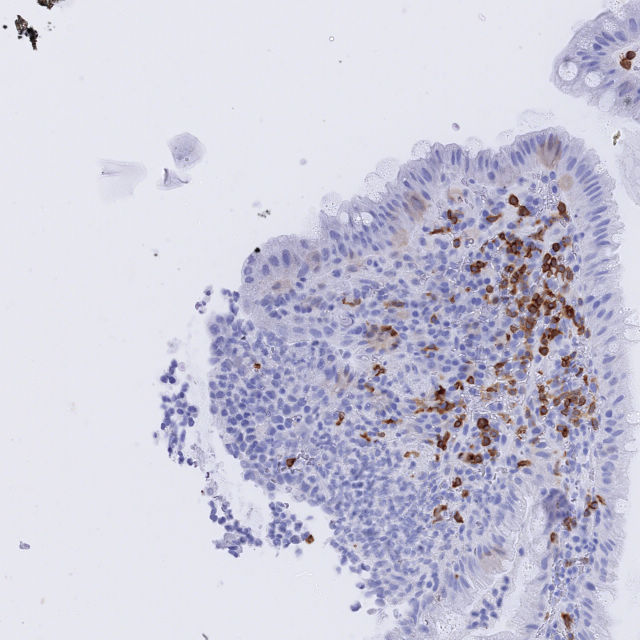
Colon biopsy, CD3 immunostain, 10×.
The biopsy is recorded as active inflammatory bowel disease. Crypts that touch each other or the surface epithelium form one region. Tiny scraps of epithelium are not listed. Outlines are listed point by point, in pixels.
Epithelium makes up about 30% of the tissue, in 3 regions, 3 cut by the border.
Epithelium:
(257, 247) (247, 258) (237, 291) (239, 310) (246, 318) (260, 315) (261, 296) (275, 282) (303, 279) (395, 248) (426, 215) (435, 198) (456, 182) (507, 189) (538, 169) (558, 175) (585, 241) (580, 287) (601, 388) (599, 439) (593, 452) (600, 521) (592, 572) (583, 583) (577, 604) (575, 639) (612, 639) (609, 628) (613, 621) (599, 598) (606, 591) (615, 597) (615, 569) (625, 538) (624, 513) (616, 511) (616, 503) (628, 500) (627, 471) (636, 452) (625, 445) (635, 441) (632, 431) (638, 424) (628, 421) (635, 411) (626, 346) (633, 340) (624, 333) (638, 325) (626, 320) (634, 311) (623, 307) (618, 281) (622, 266) (614, 252) (620, 244) (613, 236) (621, 234) (624, 224) (613, 198) (616, 181) (601, 167) (596, 151) (587, 148) (583, 139) (553, 127) (519, 135) (498, 150) (488, 147) (474, 152) (455, 142) (436, 142) (423, 156) (404, 164) (376, 196) (359, 195) (342, 203) (334, 213) (321, 212) (314, 235) (283, 234)
(631, 0) (617, 12) (601, 12) (577, 30) (555, 60) (552, 75) (560, 90) (587, 97) (597, 107) (605, 103) (612, 117) (639, 125) (639, 78) (617, 58) (639, 42) (639, 0)
(562, 485) (527, 468) (508, 480) (486, 537) (433, 575) (385, 639) (534, 639) (556, 529) (570, 512); excluding (527, 558) (529, 565) (528, 566) (525, 563) (524, 566) (526, 568) (532, 569) (535, 572) (535, 575) (533, 577) (529, 576) (529, 579) (525, 579) (525, 590) (519, 598) (520, 605) (516, 613) (506, 623) (507, 627) (514, 628) (515, 631) (503, 631) (491, 636) (472, 635) (471, 633) (478, 629) (486, 630) (492, 628) (495, 623) (500, 619) (503, 612) (504, 600) (515, 590) (515, 581) (517, 579) (519, 567) (522, 560) (524, 558)